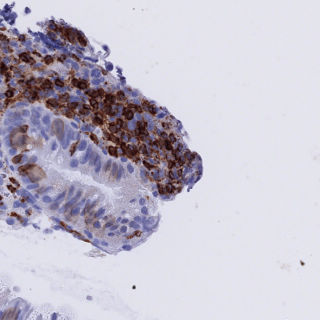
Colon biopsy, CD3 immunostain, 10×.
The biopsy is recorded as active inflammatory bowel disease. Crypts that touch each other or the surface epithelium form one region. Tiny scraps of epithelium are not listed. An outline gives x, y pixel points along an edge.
Epithelium:
3,122 15,168 50,212 82,226 104,247 138,245 153,232 147,171 103,156 68,123 39,107 21,107
0,279 0,319 74,319 58,310 48,313 39,310 27,299 15,296 11,288 1,288
Epithelium makes up about 35% of the tissue, in 2 regions, 1 cut by the border.